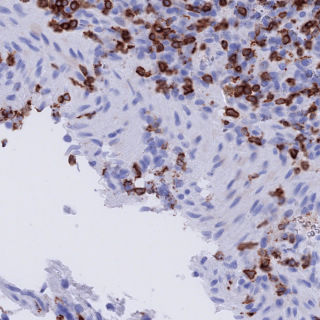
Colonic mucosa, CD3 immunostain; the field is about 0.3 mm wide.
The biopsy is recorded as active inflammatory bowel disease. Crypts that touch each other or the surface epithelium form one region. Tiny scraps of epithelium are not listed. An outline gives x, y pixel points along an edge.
There is no epithelium in this field.